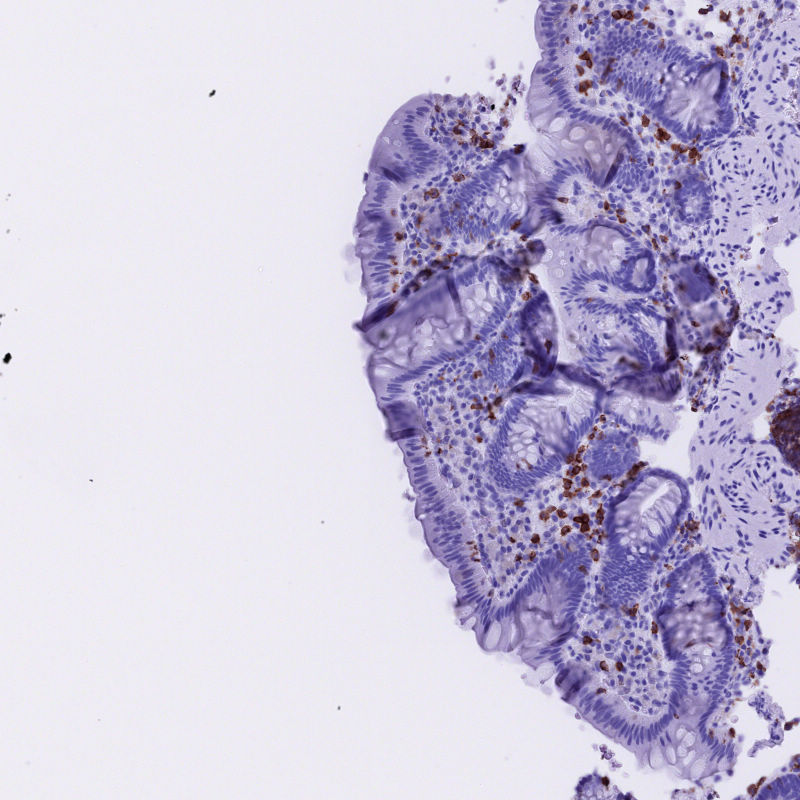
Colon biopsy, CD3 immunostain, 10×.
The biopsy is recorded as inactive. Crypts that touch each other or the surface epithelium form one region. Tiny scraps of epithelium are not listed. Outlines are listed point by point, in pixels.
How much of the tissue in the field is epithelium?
About 50%.
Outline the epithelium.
416,95 394,112 375,142 353,226 352,253 359,262 359,288 366,299 359,328 369,349 365,376 384,420 385,436 400,448 423,539 453,585 453,613 461,628 473,632 482,652 508,655 533,672 542,672 542,681 552,682 582,721 633,754 642,767 672,770 693,785 731,778 742,746 732,730 720,726 718,715 733,680 738,649 719,573 709,554 696,553 669,574 664,600 654,614 670,663 666,709 658,717 632,711 592,670 570,657 568,645 579,626 594,566 592,547 585,540 574,537 561,543 508,600 500,599 489,585 469,514 441,475 412,386 437,368 476,352 514,307 521,278 503,258 489,254 412,296 398,292 400,198 443,163 443,154 428,130 441,97 437,92
537,0 539,59 525,97 537,140 503,151 427,220 425,232 435,240 474,245 523,233 545,246 552,292 526,301 483,362 490,387 506,387 511,395 485,451 486,474 506,495 531,494 574,460 602,416 618,427 595,439 586,467 600,483 624,480 606,506 597,595 602,610 627,616 639,607 692,504 680,474 641,466 640,443 663,442 673,430 664,406 683,391 683,361 671,318 639,300 602,293 652,293 660,283 657,257 622,224 602,217 578,221 568,208 572,181 624,193 646,189 654,172 634,133 586,107 574,90 572,0
593,46 596,79 647,109 681,140 712,141 730,131 735,109 723,61 703,59 676,38 635,28 609,31
689,170 673,180 672,205 681,222 688,226 698,226 712,216 713,193 704,176
701,264 687,267 677,275 677,292 685,303 703,303 710,299 719,286 713,275
573,799 637,799 631,792 623,792 608,776 597,772 583,776 575,786
799,773 789,773 770,782 761,790 757,799 799,799